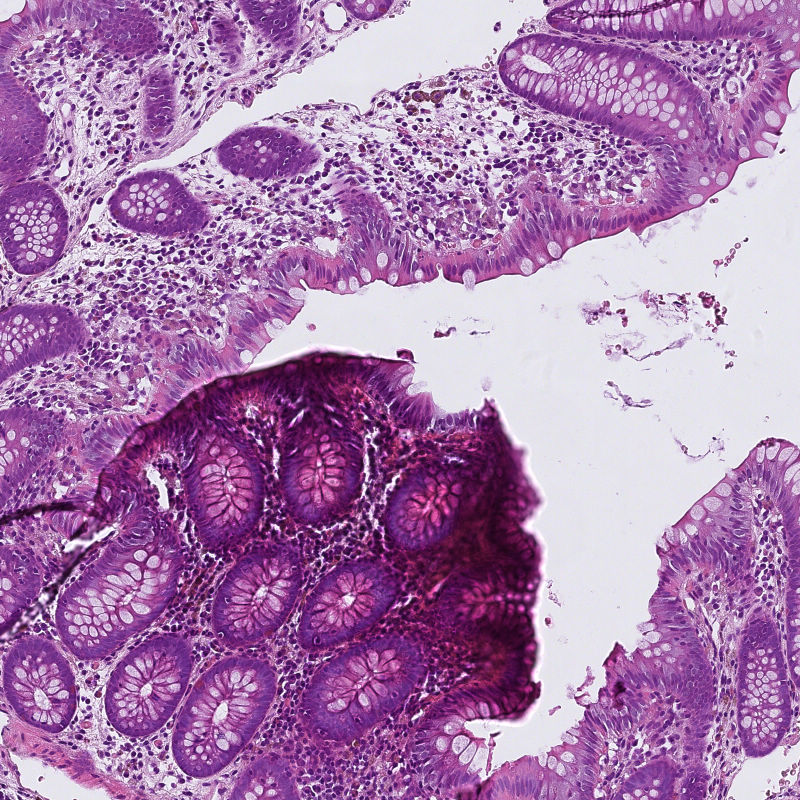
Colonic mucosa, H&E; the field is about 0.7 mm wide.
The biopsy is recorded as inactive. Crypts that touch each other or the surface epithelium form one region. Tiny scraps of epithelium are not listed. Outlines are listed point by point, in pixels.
Epithelium makes up about 55% of the tissue, in 19 regions, 8 cut by the border.
Epithelium:
(799, 0) (572, 0) (550, 13) (551, 26) (577, 35) (754, 43) (762, 54) (759, 79) (728, 113) (717, 111) (698, 87) (647, 51) (543, 33) (525, 35) (503, 49) (498, 66) (508, 90) (549, 112) (606, 128) (650, 153) (654, 182) (636, 204) (569, 205) (554, 197) (543, 181) (531, 179) (522, 189) (517, 220) (502, 241) (437, 256) (397, 230) (376, 196) (348, 187) (337, 199) (345, 245) (326, 256) (290, 246) (267, 262) (260, 293) (230, 315) (222, 345) (198, 337) (158, 337) (164, 376) (143, 414) (107, 417) (83, 437) (78, 426) (53, 411) (29, 406) (0, 411) (0, 511) (46, 460) (75, 444) (87, 477) (69, 496) (48, 502) (45, 518) (72, 540) (88, 539) (112, 525) (118, 528) (103, 555) (57, 602) (56, 627) (68, 650) (86, 661) (111, 654) (155, 622) (177, 595) (184, 557) (148, 480) (156, 455) (171, 454) (179, 462) (188, 511) (201, 542) (226, 551) (256, 529) (265, 506) (266, 473) (244, 432) (249, 407) (278, 417) (278, 485) (290, 515) (309, 526) (336, 520) (361, 493) (365, 444) (346, 410) (350, 390) (378, 399) (397, 425) (416, 433) (459, 433) (477, 416) (466, 410) (446, 413) (429, 394) (414, 391) (413, 366) (403, 359) (313, 353) (248, 371) (272, 340) (270, 331) (289, 325) (301, 311) (293, 290) (349, 295) (375, 281) (399, 287) (441, 275) (473, 287) (500, 276) (528, 276) (582, 243) (626, 229) (640, 235) (704, 205) (731, 183) (741, 164) (763, 157) (761, 146) (781, 133) (792, 110) (789, 84) (799, 69)
(133, 0) (29, 0) (0, 21) (0, 241) (20, 274) (37, 276) (57, 264) (70, 218) (50, 185) (26, 181) (45, 150) (49, 122) (13, 72) (12, 57) (23, 43) (60, 28) (82, 30) (124, 55) (152, 57) (160, 32)
(165, 66) (153, 70) (143, 83) (143, 131) (154, 141) (169, 135) (178, 118) (177, 85)
(222, 16) (213, 23) (214, 40) (219, 45) (224, 59) (234, 68) (241, 59) (243, 51) (238, 31) (230, 20)
(217, 153) (225, 169) (255, 180) (290, 178) (306, 173) (320, 157) (313, 145) (294, 133) (274, 127) (238, 130) (222, 142)
(238, 0) (251, 25) (275, 48) (290, 57) (301, 42) (298, 0)
(340, 0) (345, 9) (353, 17) (365, 22) (371, 22) (384, 16) (395, 1)
(109, 200) (109, 211) (120, 225) (160, 238) (194, 233) (209, 220) (204, 205) (179, 179) (162, 169) (125, 179)
(82, 319) (54, 304) (0, 309) (0, 387) (28, 367) (77, 350) (88, 334)
(477, 460) (436, 455) (407, 472) (389, 494) (382, 516) (388, 539) (419, 557) (445, 545) (482, 485) (485, 467)
(799, 447) (784, 439) (761, 442) (692, 506) (656, 551) (660, 567) (649, 613) (657, 638) (631, 654) (620, 648) (610, 654) (596, 700) (544, 763) (526, 756) (482, 779) (481, 771) (463, 756) (471, 747) (484, 747) (485, 741) (465, 723) (518, 719) (539, 693) (533, 680) (539, 651) (533, 608) (542, 581) (541, 554) (521, 528) (539, 500) (524, 472) (522, 452) (505, 451) (487, 492) (485, 532) (493, 555) (454, 573) (437, 604) (444, 630) (489, 646) (498, 661) (483, 677) (435, 702) (408, 739) (417, 771) (437, 789) (438, 797) (595, 799) (601, 757) (610, 743) (644, 724) (654, 698) (672, 696) (686, 719) (683, 762) (645, 765) (613, 799) (705, 799) (710, 777) (705, 752) (717, 682) (683, 591) (695, 574) (714, 573) (731, 580) (749, 569) (756, 548) (757, 493) (775, 505) (784, 526) (787, 635) (783, 647) (774, 622) (762, 612) (747, 621) (738, 646) (736, 724) (741, 745) (751, 757) (764, 757) (781, 745) (793, 716) (791, 685) (799, 690)
(8, 546) (0, 546) (0, 637) (20, 620) (36, 599) (42, 583) (42, 564) (38, 556)
(33, 637) (10, 651) (3, 664) (3, 692) (26, 724) (40, 732) (56, 734) (70, 724) (76, 713) (76, 678) (53, 644)
(176, 634) (145, 641) (110, 675) (105, 712) (121, 734) (142, 739) (157, 732) (180, 703) (194, 659) (188, 643)
(286, 543) (256, 546) (225, 576) (211, 617) (223, 643) (234, 648) (264, 640) (293, 612) (306, 566) (298, 551)
(420, 649) (387, 635) (353, 644) (316, 672) (298, 707) (309, 736) (318, 743) (342, 745) (391, 715) (425, 679) (428, 670)
(398, 575) (374, 557) (341, 563) (307, 597) (298, 628) (301, 646) (328, 651) (374, 628) (399, 597)
(270, 664) (235, 656) (199, 679) (172, 736) (172, 754) (182, 771) (193, 778) (213, 776) (244, 750) (275, 698) (277, 678)
(301, 799) (292, 769) (277, 756) (259, 759) (249, 766) (228, 799)